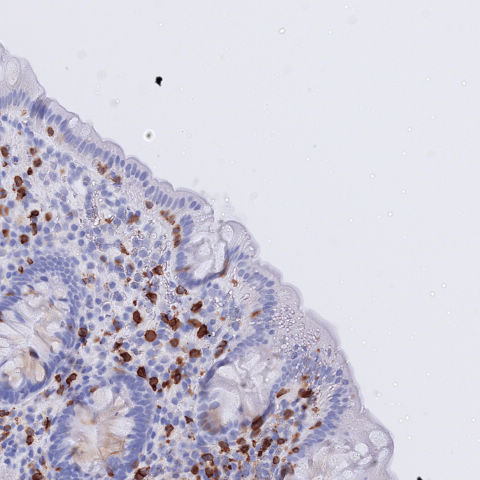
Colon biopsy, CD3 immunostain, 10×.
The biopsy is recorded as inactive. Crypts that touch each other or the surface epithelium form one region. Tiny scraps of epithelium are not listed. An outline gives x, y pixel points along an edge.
Epithelium makes up about 50% of the tissue, in 3 regions, 3 cut by the border.
Epithelium:
(0, 41) (0, 121) (18, 114) (29, 128) (156, 213) (171, 229) (173, 273) (183, 287) (199, 290) (227, 281) (241, 291) (249, 307) (248, 327) (198, 384) (199, 429) (212, 438) (244, 435) (265, 425) (295, 387) (306, 388) (320, 400) (320, 415) (286, 455) (275, 479) (397, 479) (390, 469) (392, 433) (364, 405) (336, 332) (304, 311) (299, 289) (259, 258) (259, 245) (237, 219) (216, 220) (203, 194) (154, 177) (144, 162) (48, 97) (30, 63)
(73, 256) (52, 252) (36, 257) (2, 297) (1, 404) (18, 404) (39, 393) (73, 345) (82, 305) (81, 274)
(145, 381) (118, 371) (72, 397) (49, 439) (47, 457) (56, 479) (126, 479) (137, 467) (155, 406)